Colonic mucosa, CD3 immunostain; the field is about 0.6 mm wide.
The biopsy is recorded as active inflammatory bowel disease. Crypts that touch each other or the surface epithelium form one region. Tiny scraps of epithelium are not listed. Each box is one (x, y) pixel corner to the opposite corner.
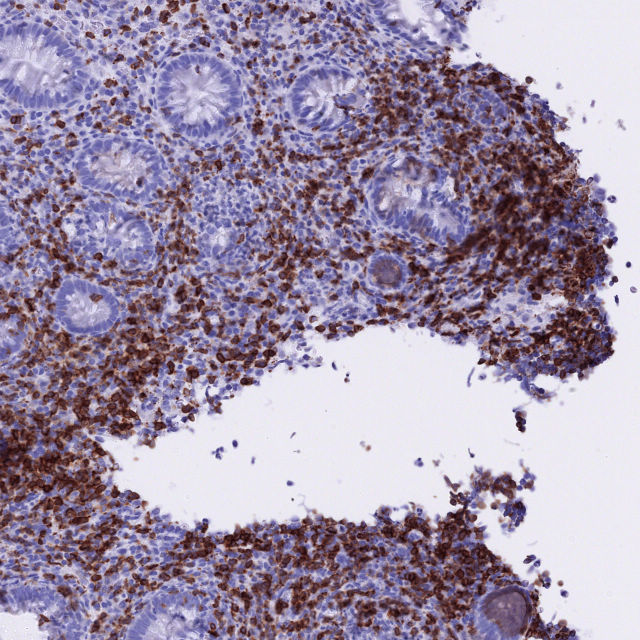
Epithelium:
(0, 22) to (89, 109)
(156, 53) to (242, 139)
(289, 67) to (368, 135)
(363, 0) to (466, 47)
(464, 87) to (510, 126)
(0, 201) to (19, 271)
(64, 200) to (153, 266)
(75, 137) to (164, 201)
(201, 218) to (243, 261)
(368, 251) to (409, 289)
(369, 158) to (465, 245)
(0, 304) to (29, 364)
(54, 280) to (119, 335)
(0, 585) to (85, 639)
(126, 589) to (224, 639)
(473, 586) to (534, 639)
Epithelium makes up about 15% of the tissue, in 16 regions, 7 cut by the border.